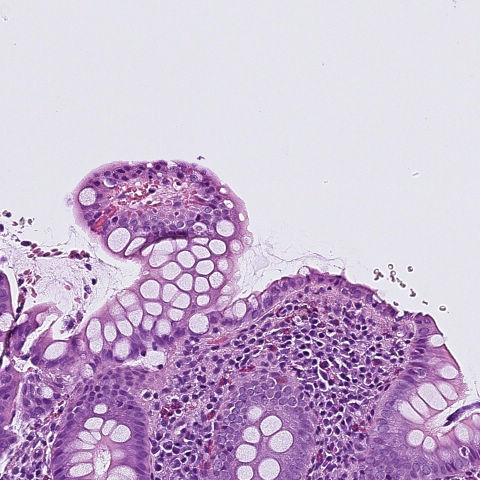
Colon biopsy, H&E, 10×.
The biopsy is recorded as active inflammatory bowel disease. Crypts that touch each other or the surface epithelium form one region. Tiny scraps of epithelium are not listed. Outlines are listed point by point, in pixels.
Epithelium:
0,273 0,459 17,438 16,399 28,421 60,400 70,378 71,398 51,449 54,479 151,479 144,396 149,378 128,363 184,339 198,341 252,322 290,293 326,285 414,332 406,366 376,418 360,479 437,478 479,466 474,406 451,414 447,430 437,435 413,404 423,386 456,387 461,380 445,343 432,342 442,334 434,319 407,310 400,315 377,290 308,266 238,297 234,279 247,248 245,209 201,166 119,162 84,181 74,196 79,223 104,250 142,263 147,273 72,336 52,337 63,315 53,302 14,308 10,282; excluding 115,195 132,179 164,177 186,182 200,197 200,203 120,208 115,204
289,379 246,379 232,391 215,424 213,467 204,479 303,479 314,430 306,400
Epithelium makes up about 55% of the tissue, in 2 regions, 2 cut by the border.